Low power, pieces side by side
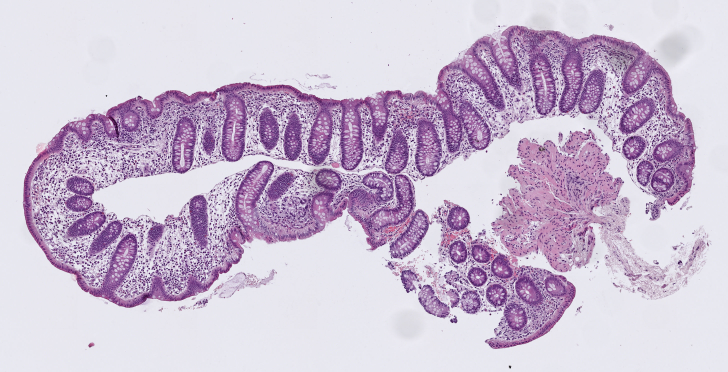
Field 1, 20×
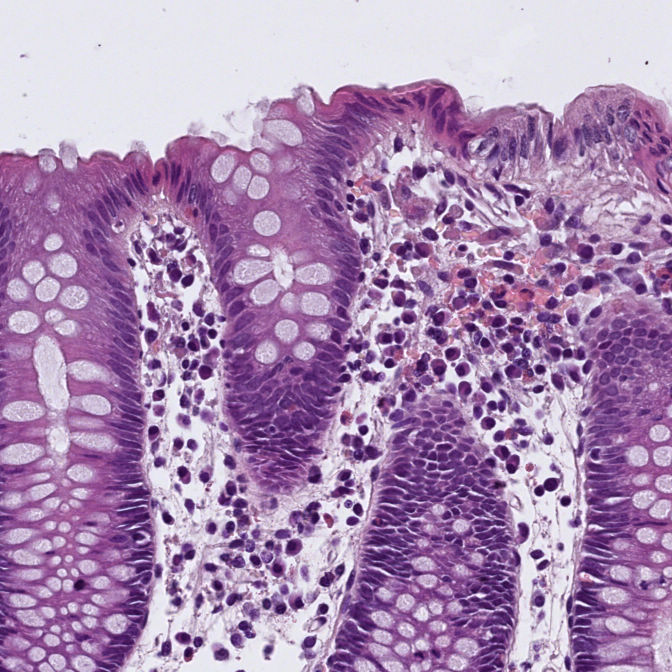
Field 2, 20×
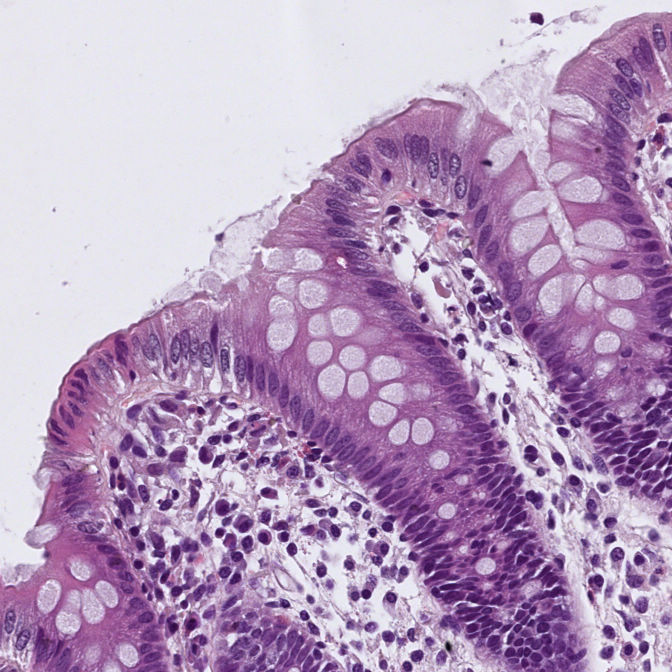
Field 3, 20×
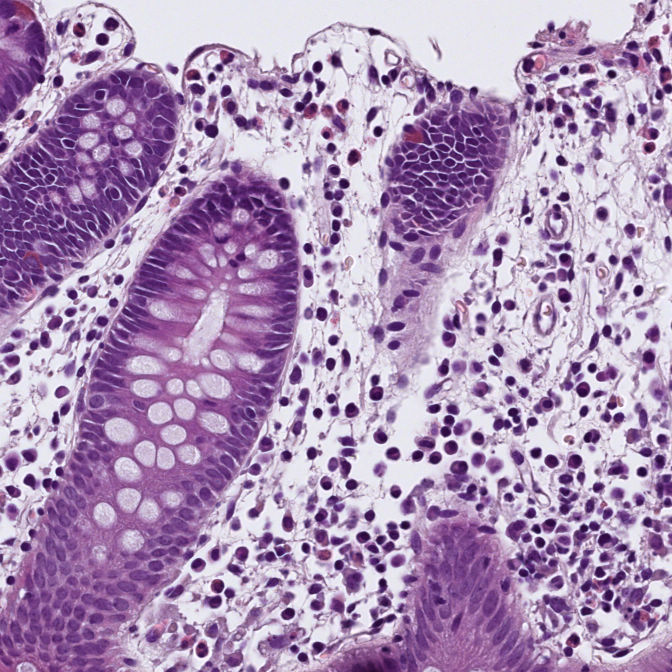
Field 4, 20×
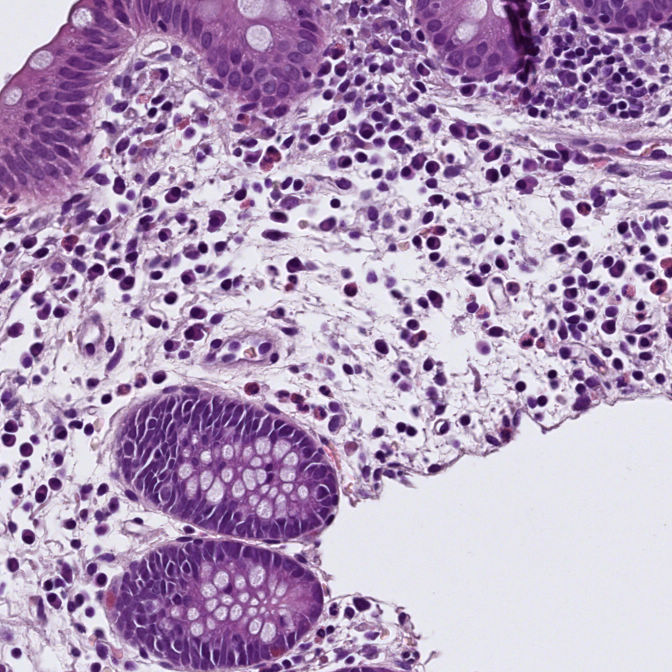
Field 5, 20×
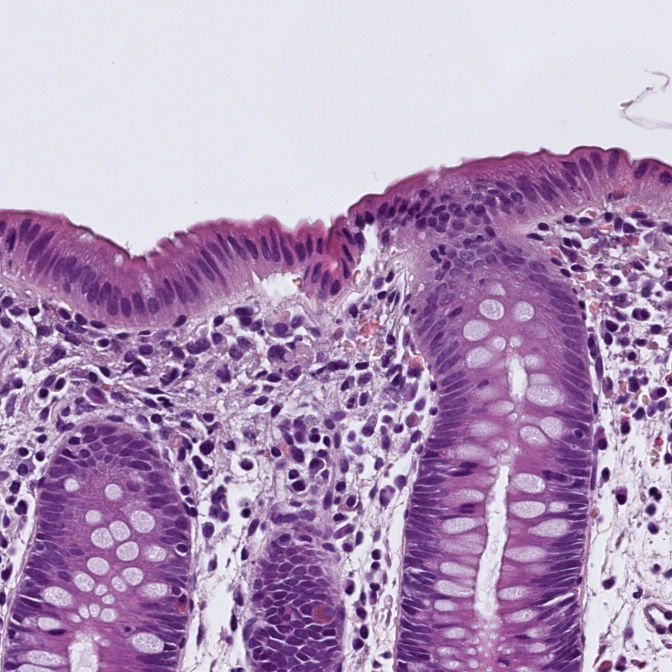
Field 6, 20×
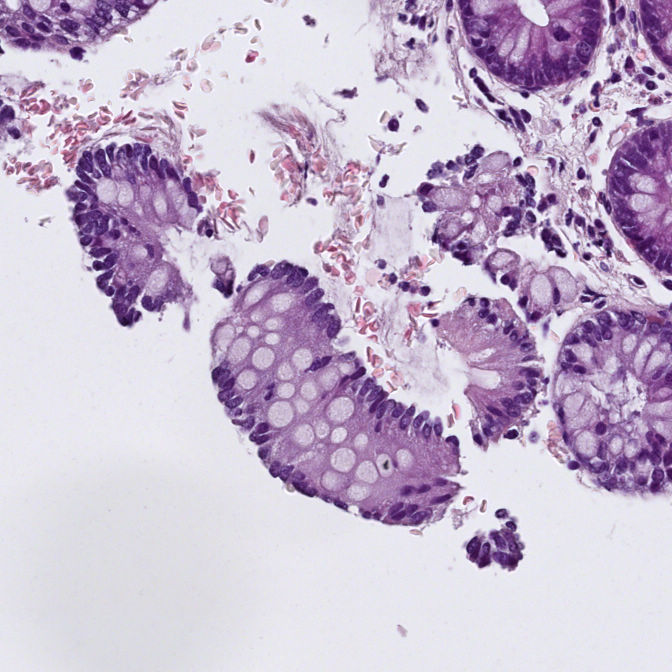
Colon biopsy, hematoxylin and eosin, low and high power.
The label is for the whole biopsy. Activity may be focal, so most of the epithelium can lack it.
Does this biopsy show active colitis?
Inactive: the epithelium is free of neutrophils.